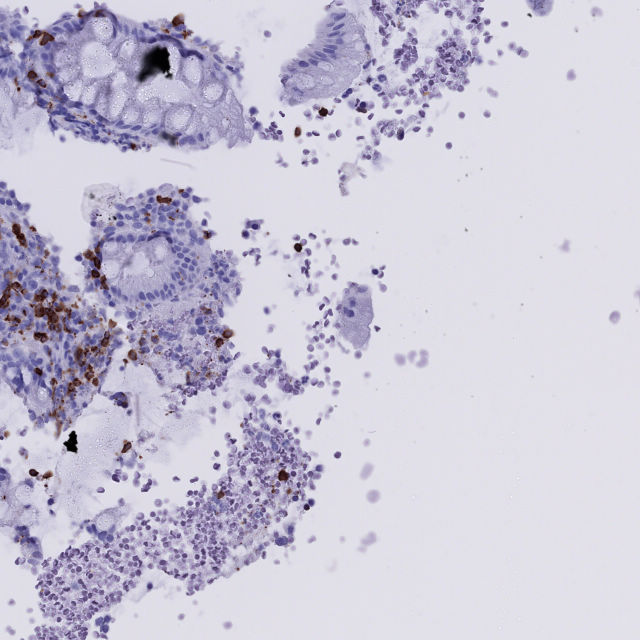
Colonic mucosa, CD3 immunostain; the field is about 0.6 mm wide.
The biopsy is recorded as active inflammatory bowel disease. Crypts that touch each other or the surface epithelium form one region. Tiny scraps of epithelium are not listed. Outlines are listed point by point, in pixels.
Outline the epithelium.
0,62 0,97 9,103 0,107 0,126 15,120 23,112 48,112 50,101 35,83 34,75 15,64
40,36 41,67 58,101 101,125 190,151 255,137 225,67 176,36 151,34 105,6
346,6 328,8 313,40 281,68 280,99 289,107 326,100 360,74 371,46 357,14
240,283 183,213 169,227 107,233 93,245 101,288 135,309 150,311 202,294 226,300 238,293
0,350 0,398 8,391 27,407 32,420 41,426 48,422 61,423 64,419 62,404 45,362 21,348
349,282 344,299 336,306 340,319 335,325 344,335 350,337 357,345 361,345 368,336 371,303 367,287 363,283
0,464 0,529 12,531 13,542 23,552 19,565 37,575 45,558 43,542 32,532 33,517 37,513 31,503 19,497 21,493 31,493 33,485 27,478 16,481 10,469
128,510 123,506 99,510 84,520 82,526 91,537 103,543 112,543 122,536 122,526 128,518
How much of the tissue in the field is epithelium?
About 25%.